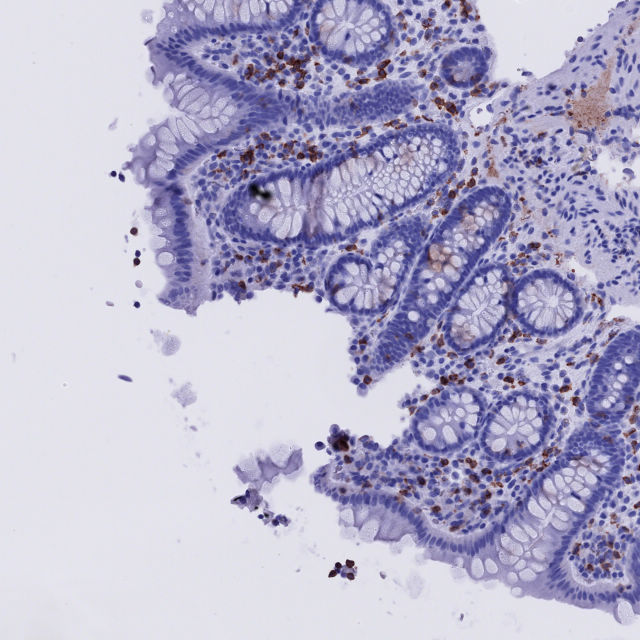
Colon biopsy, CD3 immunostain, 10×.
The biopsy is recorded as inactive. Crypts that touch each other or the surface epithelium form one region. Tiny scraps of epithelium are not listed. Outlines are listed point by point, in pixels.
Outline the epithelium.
(309, 0) (172, 0) (163, 5) (164, 17) (147, 43) (156, 80) (166, 93) (173, 93) (170, 105) (200, 131) (195, 133) (178, 118) (174, 132) (167, 119) (141, 139) (130, 163) (137, 181) (150, 190) (146, 210) (164, 240) (154, 253) (167, 281) (159, 297) (166, 307) (192, 312) (207, 296) (205, 236) (185, 187) (189, 173) (207, 156) (281, 123) (318, 128) (374, 123) (406, 112) (420, 99) (420, 87) (410, 81) (383, 83) (347, 98) (254, 87) (193, 53) (214, 39) (281, 31)
(459, 140) (445, 125) (422, 124) (312, 168) (274, 172) (231, 196) (222, 210) (223, 225) (262, 243) (341, 242) (432, 194) (457, 170)
(312, 9) (310, 37) (331, 61) (350, 66) (371, 64) (382, 59) (395, 42) (394, 18) (381, 0) (318, 0)
(461, 47) (445, 57) (441, 65) (441, 74) (451, 86) (468, 89) (487, 80) (490, 73) (489, 58) (480, 49)
(427, 222) (420, 217) (396, 221) (366, 255) (340, 257) (325, 279) (331, 304) (346, 315) (376, 316) (389, 309) (424, 242)
(503, 189) (491, 186) (474, 192) (436, 228) (397, 313) (359, 369) (364, 380) (383, 378) (402, 366) (447, 306) (444, 335) (459, 353) (489, 344) (509, 315) (540, 338) (562, 336) (579, 323) (584, 314) (582, 294) (554, 271) (542, 269) (516, 279) (503, 265) (493, 263) (471, 272) (511, 215) (511, 199)
(639, 331) (620, 335) (599, 360) (586, 397) (589, 422) (570, 437) (562, 455) (521, 499) (482, 534) (455, 537) (444, 533) (418, 508) (396, 495) (335, 479) (330, 463) (312, 473) (309, 482) (315, 492) (337, 503) (341, 513) (352, 512) (353, 528) (361, 531) (375, 522) (375, 542) (396, 544) (409, 536) (424, 550) (425, 560) (463, 569) (475, 582) (497, 580) (519, 589) (523, 596) (602, 610) (616, 620) (620, 604) (626, 602) (639, 616) (639, 535) (628, 558) (627, 585) (582, 584) (574, 578) (568, 562) (572, 543) (617, 486) (624, 470) (625, 450) (619, 435) (639, 388)
(411, 421) (414, 440) (429, 453) (460, 450) (479, 434) (486, 455) (508, 463) (544, 447) (554, 412) (543, 395) (531, 390) (516, 390) (488, 410) (480, 393) (461, 386) (431, 398)
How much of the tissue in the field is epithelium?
About 45%.